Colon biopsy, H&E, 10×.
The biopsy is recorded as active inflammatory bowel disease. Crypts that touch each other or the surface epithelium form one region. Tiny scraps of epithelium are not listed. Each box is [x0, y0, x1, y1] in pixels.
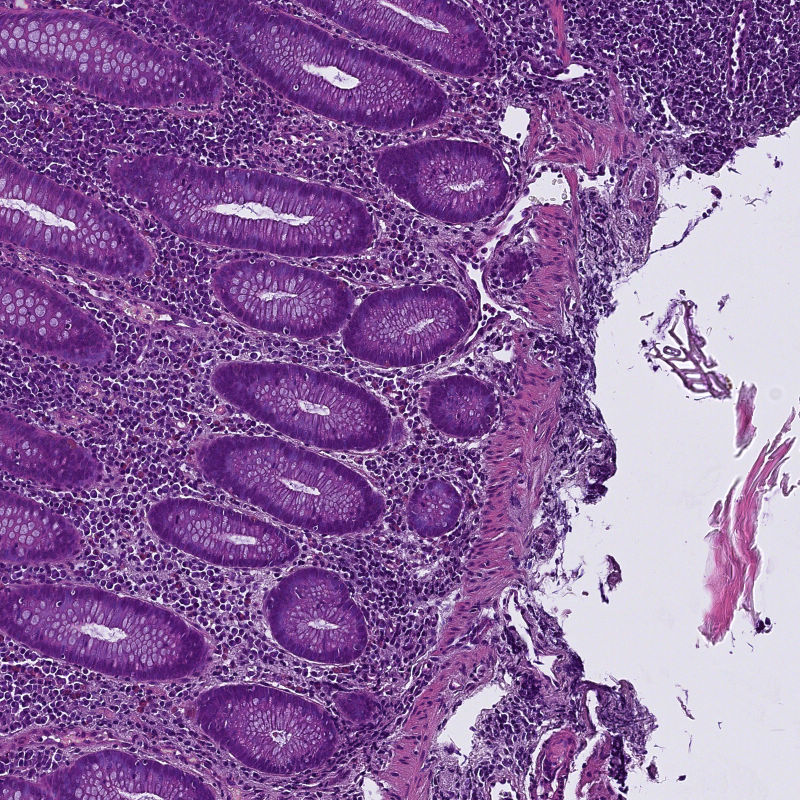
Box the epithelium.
[0, 5, 223, 108]
[165, 0, 447, 132]
[294, 0, 493, 78]
[0, 153, 153, 277]
[112, 156, 374, 258]
[377, 138, 512, 225]
[501, 252, 533, 282]
[0, 265, 111, 365]
[212, 362, 401, 452]
[213, 260, 471, 368]
[426, 375, 497, 439]
[0, 489, 81, 564]
[0, 409, 103, 489]
[149, 498, 300, 570]
[197, 436, 385, 536]
[406, 479, 463, 538]
[0, 585, 209, 683]
[264, 567, 368, 665]
[0, 749, 217, 799]
[195, 684, 339, 777]
[337, 691, 380, 724]
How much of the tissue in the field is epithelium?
About 35%.